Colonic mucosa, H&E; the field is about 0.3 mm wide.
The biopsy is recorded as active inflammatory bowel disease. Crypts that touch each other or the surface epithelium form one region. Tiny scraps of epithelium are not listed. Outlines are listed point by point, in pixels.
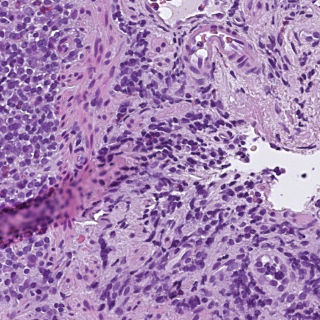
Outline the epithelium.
There is no epithelium in this field.